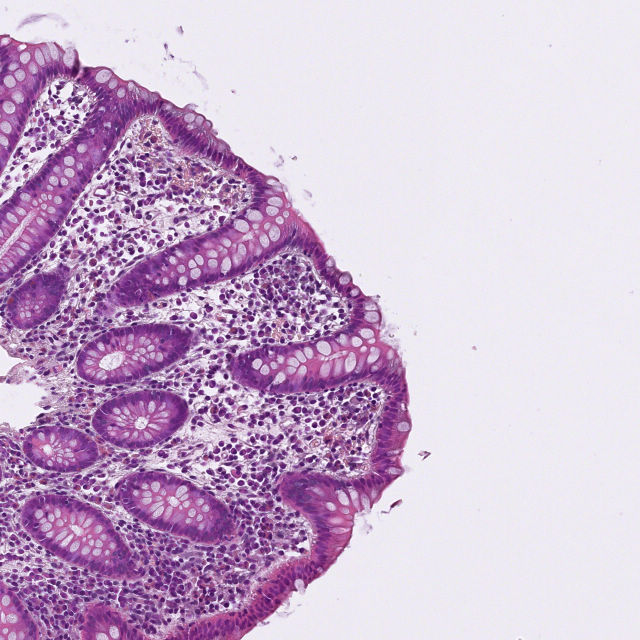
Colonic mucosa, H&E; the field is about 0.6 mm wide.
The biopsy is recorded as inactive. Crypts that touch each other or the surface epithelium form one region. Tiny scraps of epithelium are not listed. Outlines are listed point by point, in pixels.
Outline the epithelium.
(0, 34) (0, 178) (36, 102) (56, 80) (73, 81) (88, 91) (94, 104) (77, 134) (0, 208) (0, 288) (55, 236) (138, 119) (155, 118) (180, 151) (240, 178) (251, 198) (245, 208) (216, 230) (141, 262) (111, 288) (111, 301) (122, 308) (144, 305) (233, 279) (278, 254) (298, 253) (346, 301) (347, 323) (329, 335) (306, 342) (265, 345) (243, 353) (229, 365) (233, 376) (246, 387) (273, 395) (313, 393) (352, 382) (373, 383) (384, 394) (365, 474) (343, 479) (296, 472) (284, 478) (280, 487) (283, 499) (310, 523) (310, 551) (275, 569) (240, 608) (176, 626) (163, 637) (151, 639) (116, 611) (98, 605) (88, 612) (82, 628) (82, 639) (241, 639) (293, 592) (307, 588) (336, 562) (352, 537) (355, 517) (371, 509) (402, 475) (401, 458) (412, 429) (406, 369) (396, 349) (383, 338) (384, 320) (377, 301) (353, 282) (350, 273) (337, 267) (313, 228) (292, 206) (281, 183) (237, 155) (217, 136) (205, 116) (189, 105) (178, 106) (156, 91) (125, 80) (107, 67) (83, 65) (74, 48) (66, 49) (55, 42) (18, 41)
(66, 263) (36, 275) (12, 294) (6, 305) (6, 315) (14, 326) (24, 331) (33, 329) (58, 311) (72, 276)
(193, 336) (169, 323) (136, 323) (114, 328) (77, 354) (80, 377) (98, 387) (126, 385) (184, 358)
(23, 508) (26, 529) (56, 556) (112, 579) (138, 576) (129, 547) (97, 508) (62, 494) (40, 494)
(23, 444) (29, 461) (57, 475) (83, 471) (92, 466) (100, 455) (90, 437) (77, 429) (61, 425) (35, 428)
(184, 399) (170, 391) (123, 394) (95, 413) (93, 425) (104, 441) (117, 448) (149, 449) (168, 440) (185, 424) (190, 412)
(120, 485) (124, 508) (156, 529) (204, 544) (220, 542) (234, 530) (234, 518) (220, 500) (172, 473) (141, 471)
(0, 581) (0, 639) (40, 639) (37, 624) (12, 588)
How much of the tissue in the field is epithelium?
About 45%.